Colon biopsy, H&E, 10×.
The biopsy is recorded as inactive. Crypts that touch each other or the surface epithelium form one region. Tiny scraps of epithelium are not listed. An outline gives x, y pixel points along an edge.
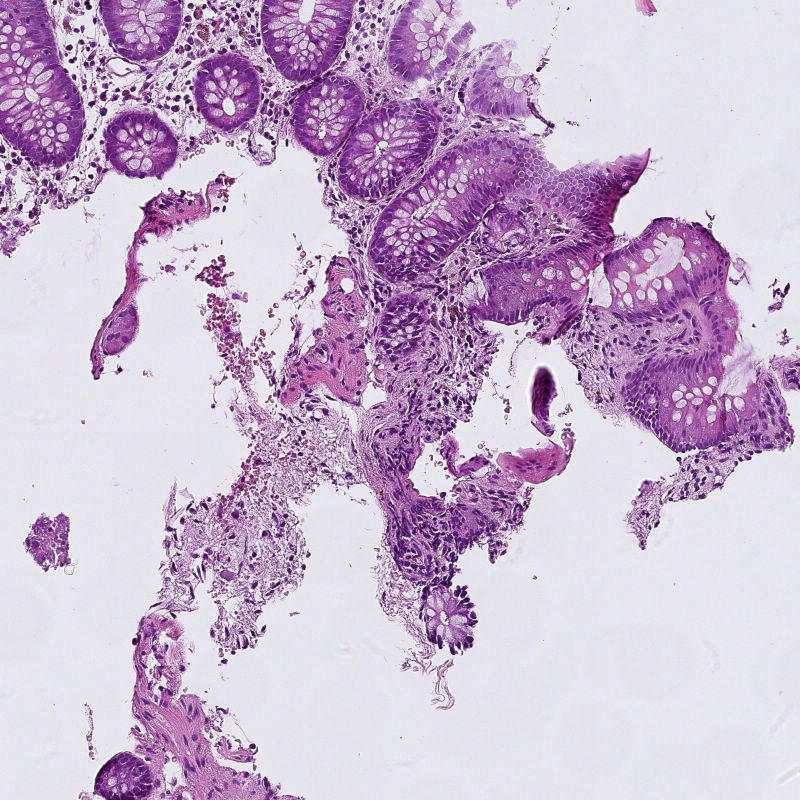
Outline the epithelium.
0,0 0,133 39,164 66,166 79,152 86,113 59,58 48,7
100,1 108,36 125,59 148,63 173,47 182,25 181,0
116,118 105,131 105,154 114,169 129,178 161,177 174,166 179,143 158,115 130,111
226,54 201,64 194,81 194,95 205,120 224,133 243,130 255,117 261,100 261,86 250,63 237,55
264,0 266,51 285,78 309,83 293,107 294,138 315,156 340,154 338,181 348,195 364,200 391,194 434,148 440,123 435,109 424,100 393,101 366,115 366,97 355,81 322,76 344,49 357,0 315,0 306,22 299,14 304,0
410,0 391,31 387,64 401,81 413,84 425,79 429,82 439,79 469,46 475,30 467,23 449,38 446,28 436,30 433,19 417,15 424,6 422,0
494,47 473,77 469,106 479,114 498,119 536,115 540,82 533,73 509,75 512,55 506,54 501,44
379,217 368,260 388,281 411,283 436,268 479,226 498,254 525,248 532,238 530,224 502,201 512,196 535,200 560,214 573,235 535,257 471,272 459,294 464,309 509,326 526,321 539,306 552,307 557,320 540,337 549,344 551,338 580,326 590,276 601,268 610,287 608,311 621,321 635,324 693,308 704,329 697,348 685,355 650,358 625,376 620,391 624,411 682,454 715,447 758,427 764,411 758,384 750,380 740,394 722,390 740,321 727,288 731,260 711,231 698,222 661,217 621,249 609,251 615,213 645,171 646,154 559,170 524,138 480,137 448,150
414,294 405,293 393,298 387,304 380,321 378,345 384,357 391,362 413,354 422,342 426,328 426,308 421,298
543,371 536,376 532,386 532,407 539,430 550,438 554,431 549,423 549,408 556,394 556,386 550,374
571,455 550,440 544,449 521,449 516,455 506,453 502,464 507,473 519,481 539,484 564,471
427,588 421,597 420,613 429,640 454,650 469,647 477,618 465,591 459,587 452,589 446,582
95,779 95,791 105,799 146,799 155,787 150,766 129,752 117,754 101,768
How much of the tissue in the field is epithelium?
About 35%.